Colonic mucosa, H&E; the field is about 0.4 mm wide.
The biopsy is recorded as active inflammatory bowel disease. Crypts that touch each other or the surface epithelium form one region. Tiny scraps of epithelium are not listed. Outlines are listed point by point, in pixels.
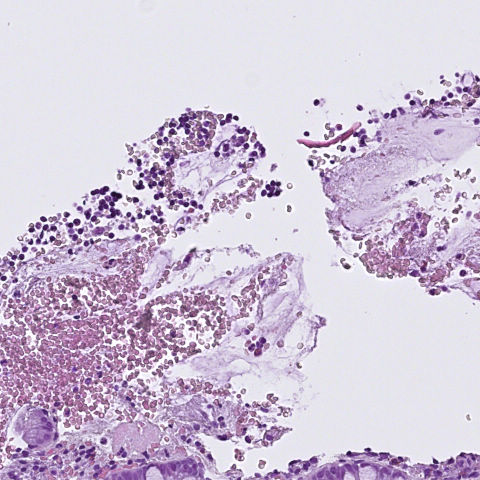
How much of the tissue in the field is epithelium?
Under 5%.
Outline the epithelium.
31,406 18,416 14,424 14,431 33,451 52,441 55,424 46,410
210,479 191,458 154,462 135,469 118,471 107,479
307,479 412,479 400,470 368,460 327,464